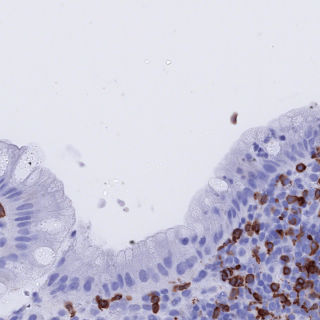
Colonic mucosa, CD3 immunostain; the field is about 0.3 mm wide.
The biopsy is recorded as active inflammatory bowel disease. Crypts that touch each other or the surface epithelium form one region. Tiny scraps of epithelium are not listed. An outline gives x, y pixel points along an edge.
Epithelium makes up about 55% of the tissue, in 1 region, 1 cut by the border.
Epithelium:
(319, 105) (292, 109) (244, 132) (192, 199) (182, 224) (118, 250) (93, 242) (91, 225) (77, 220) (63, 182) (30, 159) (26, 146) (0, 139) (0, 205) (10, 234) (0, 256) (0, 300) (36, 283) (55, 302) (107, 302) (190, 274) (275, 176) (319, 157)